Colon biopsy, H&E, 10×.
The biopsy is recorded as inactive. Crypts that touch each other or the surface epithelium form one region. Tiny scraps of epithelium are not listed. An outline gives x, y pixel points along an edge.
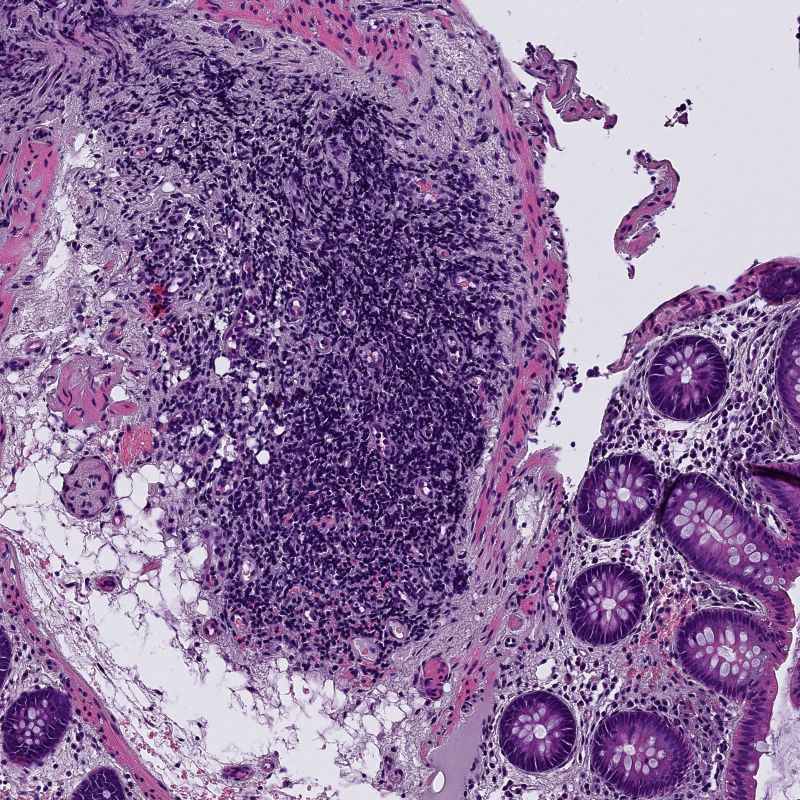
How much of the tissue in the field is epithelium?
About 10%.
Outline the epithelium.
54,15 67,16 74,12 77,7 86,0 43,0
697,335 671,341 658,353 647,374 647,390 654,409 679,422 709,413 724,397 729,383 728,367 721,351 711,340
790,260 772,262 761,273 759,291 762,297 772,304 778,305 799,297 799,265
799,315 782,338 775,378 783,406 799,429
611,456 585,479 576,499 578,520 589,534 606,541 624,537 657,510 667,537 695,569 741,588 764,607 761,616 705,609 675,632 681,666 741,712 723,787 714,799 756,799 756,776 779,690 776,672 789,655 796,625 799,656 788,688 799,712 799,624 788,592 799,577 799,463 757,474 785,524 779,535 701,473 680,475 658,504 654,464 638,453
1,626 0,626 0,691 9,676 13,658 12,643 10,638
624,564 601,563 590,567 569,589 566,618 573,634 582,642 596,647 615,645 627,637 641,619 647,598 641,576
56,689 25,692 1,721 4,753 12,763 24,768 40,764 64,738 73,708 68,697
126,791 115,770 100,767 82,781 69,799 126,799
533,691 506,708 498,738 510,763 531,774 544,774 571,758 578,726 562,700 546,691
600,724 590,745 593,769 607,784 634,798 658,797 688,784 695,763 693,748 663,717 626,710